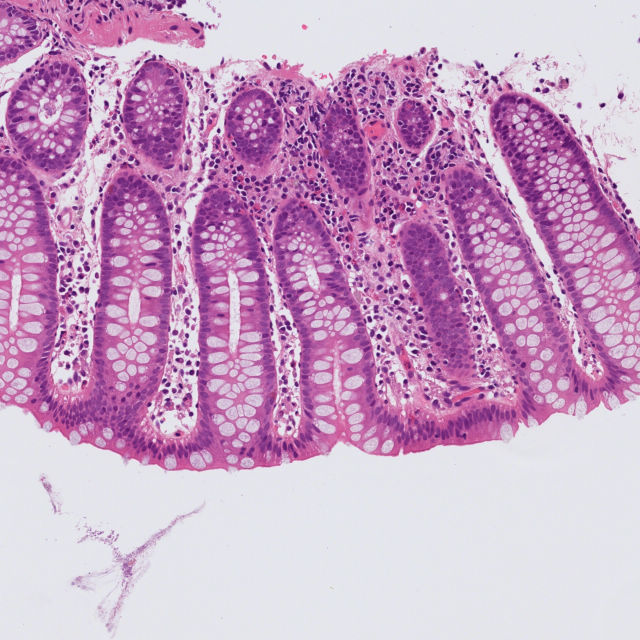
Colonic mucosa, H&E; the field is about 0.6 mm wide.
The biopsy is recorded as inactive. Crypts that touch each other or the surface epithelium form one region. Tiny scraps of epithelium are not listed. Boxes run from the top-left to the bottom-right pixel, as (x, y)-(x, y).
Epithelium:
(0, 92)-(639, 472)
(0, 1)-(42, 67)
(6, 59)-(90, 175)
(123, 60)-(188, 170)
(129, 0)-(182, 17)
(225, 86)-(284, 172)
(320, 104)-(372, 207)
(395, 100)-(435, 150)
(400, 221)-(476, 380)
Epithelium makes up about 60% of the tissue, in 9 regions, 3 cut by the border.